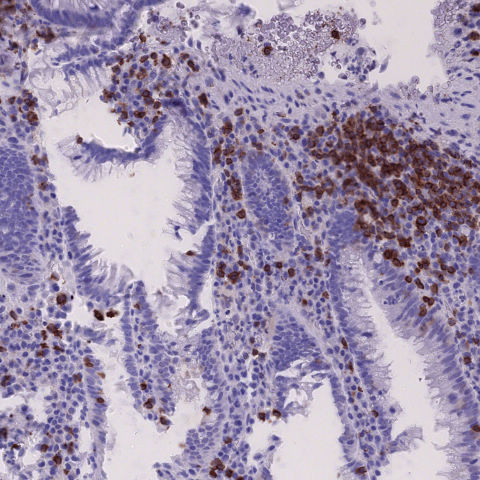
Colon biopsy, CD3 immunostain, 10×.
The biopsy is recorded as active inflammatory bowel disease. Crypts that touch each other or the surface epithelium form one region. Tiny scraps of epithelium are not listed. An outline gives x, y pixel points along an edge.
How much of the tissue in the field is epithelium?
About 35%.
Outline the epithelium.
(29, 86) (51, 107) (90, 96) (104, 86) (117, 67) (109, 56) (93, 56) (81, 62) (73, 59) (120, 47) (147, 10) (172, 0) (98, 0) (91, 4) (81, 0) (28, 0) (36, 13) (52, 24) (83, 30) (94, 38) (60, 40) (48, 47) (28, 76)
(179, 97) (163, 103) (148, 131) (132, 150) (108, 147) (77, 134) (61, 148) (75, 173) (86, 181) (95, 181) (105, 173) (140, 162) (154, 163) (170, 149) (179, 187) (173, 203) (175, 216) (167, 222) (177, 242) (184, 239) (184, 234) (192, 239) (186, 250) (170, 255) (164, 285) (151, 292) (129, 267) (108, 262) (100, 256) (103, 251) (89, 242) (91, 234) (79, 227) (81, 218) (75, 208) (67, 206) (63, 210) (68, 256) (79, 294) (103, 310) (118, 305) (122, 311) (119, 320) (108, 328) (94, 329) (79, 324) (74, 327) (77, 335) (112, 360) (107, 363) (92, 352) (83, 356) (93, 448) (87, 479) (106, 478) (102, 469) (103, 455) (114, 442) (107, 416) (110, 399) (106, 385) (116, 363) (124, 373) (115, 384) (117, 389) (133, 396) (139, 390) (134, 340) (127, 313) (130, 300) (140, 320) (139, 331) (149, 344) (155, 390) (162, 410) (173, 414) (182, 401) (196, 403) (199, 408) (198, 424) (186, 432) (178, 446) (180, 453) (173, 455) (171, 460) (199, 471) (214, 451) (226, 417) (226, 382) (216, 333) (212, 325) (206, 324) (210, 314) (200, 302) (215, 250) (215, 233) (209, 225) (214, 211) (210, 149) (203, 127)
(0, 146) (0, 268) (35, 293) (45, 266) (38, 251) (34, 174) (22, 152)
(251, 150) (241, 165) (245, 204) (267, 240) (285, 251) (295, 234) (289, 183) (267, 154)
(342, 208) (332, 216) (327, 229) (327, 286) (338, 324) (368, 394) (381, 449) (387, 455) (409, 452) (423, 438) (423, 432) (418, 426) (399, 433) (394, 431) (402, 409) (391, 397) (391, 368) (385, 360) (382, 336) (371, 314) (373, 307) (382, 313) (396, 336) (413, 346) (422, 361) (423, 378) (436, 408) (435, 424) (449, 436) (440, 448) (446, 462) (441, 475) (444, 479) (479, 479) (479, 405) (459, 364) (454, 332) (420, 295) (402, 266) (379, 244) (365, 218) (352, 208)
(279, 304) (273, 310) (267, 361) (276, 416) (284, 422) (306, 416) (313, 393) (325, 385) (342, 429) (337, 440) (342, 463) (337, 474) (340, 479) (370, 479) (358, 456) (356, 433) (337, 376) (304, 323) (289, 306)
(279, 436) (273, 435) (268, 442) (268, 448) (269, 450) (263, 455) (262, 459) (259, 463) (258, 475) (256, 479) (275, 479) (272, 472) (272, 464) (273, 463) (273, 455) (274, 454) (273, 451) (280, 444) (280, 438)